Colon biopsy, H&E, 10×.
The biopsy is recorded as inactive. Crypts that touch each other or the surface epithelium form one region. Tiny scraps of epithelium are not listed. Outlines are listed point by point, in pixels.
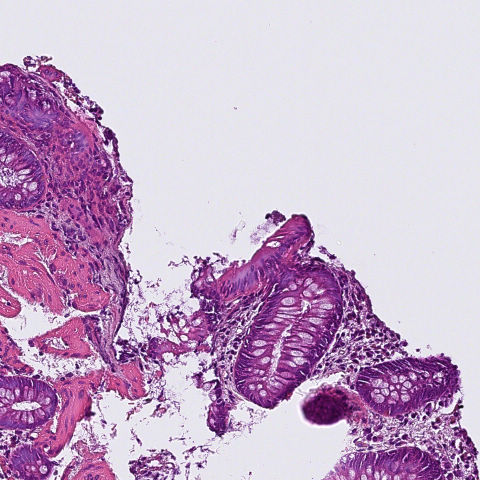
Epithelium:
0,126 0,209 20,212 33,208 47,189 45,171 28,145
0,67 0,100 6,108 33,126 44,129 54,124 59,117 54,98 12,64
305,215 272,215 278,229 249,261 218,274 203,270 190,287 198,308 189,316 171,315 150,343 151,352 178,357 199,349 227,302 261,291 262,304 234,365 234,384 263,409 287,400 329,348 345,304 332,271 299,256 313,234
0,373 0,428 30,432 52,422 59,410 59,394 54,387 36,377
455,367 445,359 408,356 363,369 355,388 371,409 397,416 448,393 458,379
52,446 47,442 39,441 19,448 8,463 9,470 21,479 48,479 55,465 55,452
349,400 344,393 321,394 305,411 316,422 329,425 341,420 350,411
433,456 417,447 402,445 392,451 349,456 324,479 445,479
Epithelium makes up about 35% of the tissue, in 8 regions, 5 cut by the border.